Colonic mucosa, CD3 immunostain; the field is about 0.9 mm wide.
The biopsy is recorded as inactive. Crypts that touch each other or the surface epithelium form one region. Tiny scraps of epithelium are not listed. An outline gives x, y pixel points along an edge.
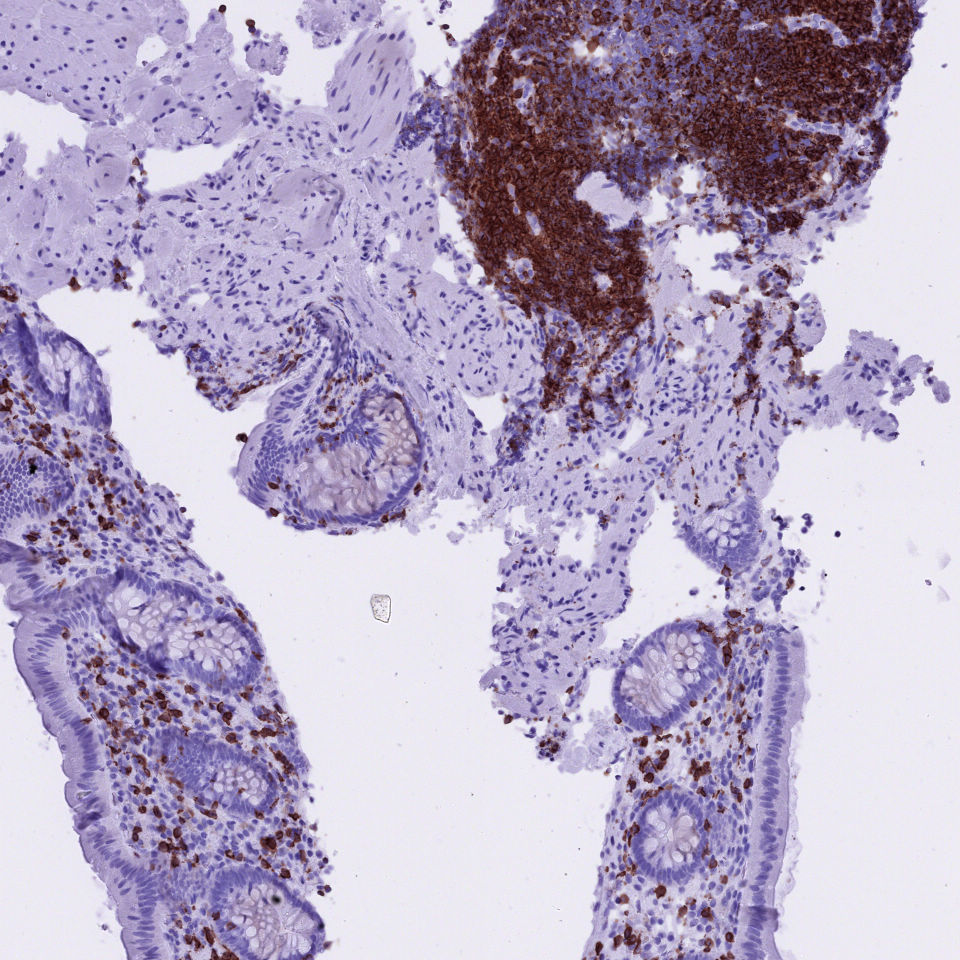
Epithelium:
8,316 0,346 20,376 56,413 88,429 109,431 110,392 84,344 37,315
325,342 310,364 269,398 232,476 240,494 262,510 286,501 324,525 370,522 388,515 414,488 425,437 405,398 382,384 361,393 341,431 295,436 294,424 330,353
0,445 0,583 5,605 18,617 14,662 44,734 54,738 62,756 64,799 83,854 114,906 126,958 169,959 163,914 197,901 205,872 124,844 105,782 99,732 67,682 64,647 79,633 99,630 155,673 183,676 223,695 240,692 258,677 264,648 239,618 177,580 154,580 121,566 74,585 53,581 39,558 14,536 73,497 71,476 37,452
752,491 739,500 713,502 687,514 677,524 678,538 713,569 732,573 750,566 759,555 761,500
711,627 685,619 647,636 614,676 611,696 618,719 636,731 657,733 688,715 720,677 719,641
799,632 779,637 771,650 753,795 753,848 735,948 718,955 685,953 669,959 783,959 775,940 780,926 776,886 794,815 793,731 804,718 809,699 806,644
158,733 156,757 164,774 201,806 241,817 263,816 274,807 277,782 251,755 183,728
215,876 208,916 223,944 245,959 313,959 325,924 311,903 258,867 230,867
667,787 651,796 637,815 631,850 647,878 674,886 690,880 707,856 720,849 727,822 686,791
Epithelium makes up about 20% of the tissue, in 9 regions, 4 cut by the border.